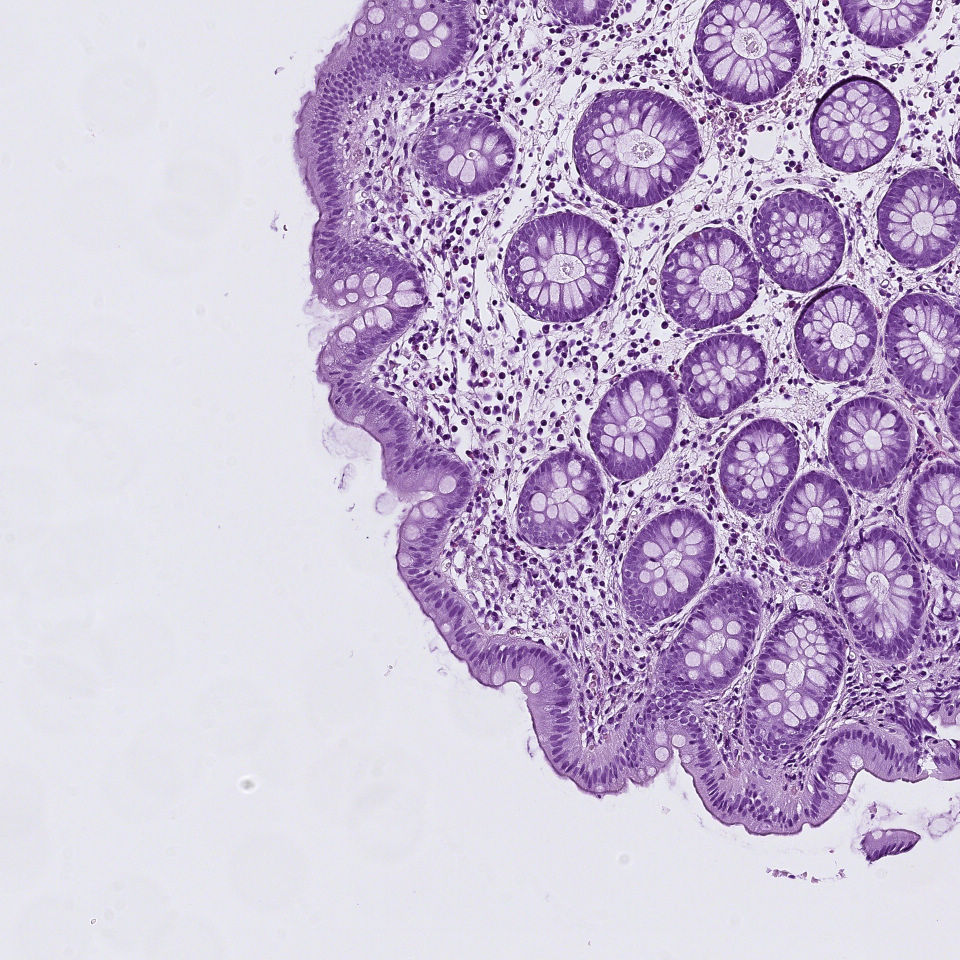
Colonic mucosa, H&E; the field is about 0.9 mm wide.
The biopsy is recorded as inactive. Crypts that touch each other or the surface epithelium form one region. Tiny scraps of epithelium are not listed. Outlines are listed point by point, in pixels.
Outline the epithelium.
(368, 0) (347, 38) (319, 68) (315, 88) (296, 119) (295, 155) (318, 210) (310, 280) (326, 306) (352, 312) (327, 339) (316, 360) (317, 376) (328, 388) (335, 416) (380, 445) (389, 488) (402, 499) (417, 499) (398, 529) (397, 571) (452, 654) (484, 687) (519, 685) (546, 760) (561, 778) (594, 796) (618, 794) (630, 783) (647, 784) (670, 766) (676, 751) (717, 820) (753, 835) (786, 836) (828, 820) (847, 798) (838, 788) (850, 787) (863, 770) (890, 783) (959, 780) (959, 739) (934, 736) (935, 720) (945, 728) (959, 726) (959, 699) (942, 690) (908, 693) (894, 701) (897, 723) (922, 736) (918, 752) (879, 730) (848, 725) (827, 742) (797, 799) (776, 799) (755, 782) (741, 785) (729, 778) (695, 700) (727, 687) (753, 647) (763, 600) (748, 579) (725, 579) (693, 609) (658, 661) (651, 701) (617, 744) (594, 752) (583, 745) (568, 665) (544, 646) (483, 631) (440, 571) (449, 525) (472, 491) (471, 472) (463, 462) (419, 445) (405, 409) (366, 378) (376, 359) (417, 320) (428, 295) (412, 264) (353, 238) (354, 195) (343, 153) (346, 123) (361, 97) (377, 86) (432, 84) (467, 62) (475, 46) (473, 0)
(432, 124) (421, 138) (416, 158) (427, 180) (446, 192) (475, 197) (503, 185) (517, 158) (513, 140) (504, 128) (483, 115) (470, 114)
(548, 0) (562, 18) (581, 27) (597, 23) (616, 0)
(617, 89) (584, 112) (572, 153) (591, 189) (641, 209) (664, 201) (691, 177) (703, 146) (694, 119) (677, 101) (651, 89); excluding (618, 140) (629, 132) (644, 132) (664, 148) (664, 154) (657, 162) (647, 166) (628, 164) (618, 156)
(713, 1) (697, 26) (694, 46) (707, 82) (725, 99) (745, 105) (776, 97) (793, 79) (804, 50) (793, 10) (784, 0); excluding (736, 32) (740, 29) (755, 29) (766, 43) (766, 52) (762, 56) (760, 56) (759, 52) (761, 45) (757, 42) (755, 36) (752, 33) (742, 34) (740, 36) (740, 40) (746, 45) (746, 51) (750, 54) (753, 54) (755, 58) (752, 59) (739, 54) (733, 46)
(866, 75) (852, 75) (833, 85) (817, 102) (809, 119) (810, 137) (820, 160) (848, 174) (863, 172) (882, 161) (895, 145) (901, 128) (897, 99) (882, 83)
(839, 0) (850, 32) (882, 50) (894, 49) (916, 38) (931, 18) (934, 0) (900, 0) (892, 8) (881, 8) (869, 0)
(572, 211) (526, 223) (505, 251) (503, 275) (509, 293) (527, 315) (544, 322) (571, 323) (590, 316) (611, 297) (623, 260) (612, 234) (594, 219); excluding (549, 264) (554, 256) (564, 255) (575, 257) (584, 267) (584, 274) (582, 276) (575, 278) (573, 276) (574, 270) (573, 264) (570, 261) (565, 261) (561, 265) (559, 265) (557, 268) (558, 269) (557, 278) (555, 280) (549, 279) (548, 278)
(836, 209) (801, 189) (769, 199) (753, 227) (755, 254) (741, 236) (725, 227) (688, 235) (666, 257) (661, 270) (666, 312) (680, 325) (700, 331) (736, 320) (758, 296) (761, 263) (776, 283) (804, 294) (827, 283) (842, 264) (847, 243)
(915, 169) (891, 185) (877, 211) (877, 228) (894, 259) (925, 269) (943, 261) (959, 244) (959, 189) (940, 173)
(662, 371) (641, 370) (613, 386) (590, 421) (590, 446) (618, 479) (630, 481) (650, 472) (677, 432) (678, 390)
(753, 337) (733, 333) (715, 335) (688, 354) (681, 367) (681, 377) (689, 406) (698, 416) (707, 419) (725, 416) (748, 402) (763, 386) (769, 363) (762, 346)
(851, 285) (819, 292) (803, 308) (793, 328) (793, 345) (816, 377) (841, 383) (860, 376) (876, 351) (879, 330) (874, 307) (862, 291); excluding (835, 324) (845, 324) (853, 330) (854, 341) (850, 346) (838, 348) (834, 345) (831, 338) (832, 328)
(908, 294) (888, 314) (886, 356) (899, 382) (914, 396) (931, 400) (958, 383) (947, 422) (959, 443) (959, 313) (940, 297)
(576, 450) (547, 458) (521, 489) (516, 506) (518, 530) (522, 539) (534, 547) (572, 542) (599, 512) (604, 500) (600, 472) (592, 459)
(690, 508) (676, 508) (652, 520) (636, 536) (622, 564) (622, 605) (644, 628) (678, 613) (710, 574) (717, 535)
(771, 418) (744, 427) (727, 445) (720, 463) (724, 495) (733, 507) (751, 517) (771, 511) (795, 477) (801, 460) (792, 431)
(820, 471) (803, 475) (795, 483) (777, 522) (776, 538) (781, 549) (799, 568) (815, 568) (834, 552) (852, 514) (839, 482)
(863, 396) (836, 413) (828, 429) (827, 444) (838, 473) (861, 491) (872, 493) (889, 487) (898, 476) (910, 451) (912, 433) (892, 404)
(938, 462) (913, 484) (908, 525) (928, 560) (959, 581) (959, 466)
(814, 609) (788, 613) (766, 638) (757, 660) (745, 730) (752, 754) (765, 767) (785, 760) (816, 729) (842, 681) (846, 645) (832, 622)
(877, 527) (862, 534) (851, 547) (838, 573) (835, 593) (864, 650) (880, 661) (897, 664) (917, 646) (924, 622) (924, 583) (898, 535)
(942, 584) (936, 591) (931, 610) (941, 620) (949, 621) (959, 614) (959, 591) (950, 585)
(861, 845) (866, 856) (876, 861) (886, 856) (895, 856) (909, 852) (917, 844) (919, 837) (914, 832) (906, 829) (878, 828) (869, 832) (864, 837)
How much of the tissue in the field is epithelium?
About 50%.